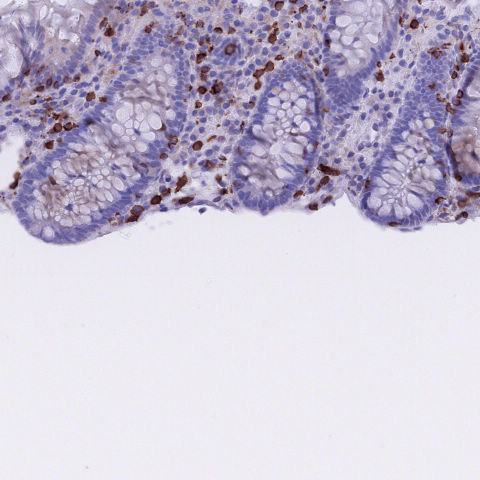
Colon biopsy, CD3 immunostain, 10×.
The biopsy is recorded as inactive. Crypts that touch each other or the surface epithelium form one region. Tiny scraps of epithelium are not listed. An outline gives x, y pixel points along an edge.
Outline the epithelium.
(122, 0) (64, 4) (29, 0) (0, 6) (0, 104) (24, 79) (38, 91) (64, 88)
(170, 20) (141, 30) (97, 105) (21, 174) (12, 207) (38, 240) (93, 239) (158, 176) (190, 98) (189, 63)
(468, 0) (329, 0) (322, 77) (303, 62) (281, 67) (265, 81) (233, 150) (230, 189) (242, 207) (268, 216) (293, 200) (316, 167) (326, 118) (341, 116) (362, 100) (413, 7) (439, 2) (455, 9)
(479, 30) (449, 120) (446, 95) (455, 56) (437, 46) (420, 56) (404, 107) (363, 185) (361, 208) (372, 222) (417, 227) (444, 202) (452, 174) (464, 185) (479, 185)
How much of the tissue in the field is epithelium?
About 55%.